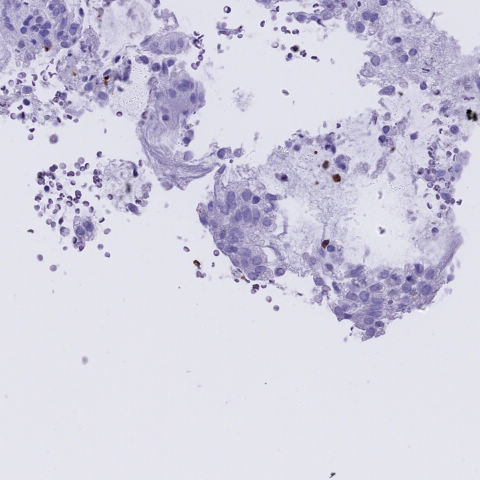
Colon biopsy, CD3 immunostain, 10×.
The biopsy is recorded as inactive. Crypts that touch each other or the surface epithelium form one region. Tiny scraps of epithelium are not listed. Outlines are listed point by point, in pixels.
Epithelium makes up about 15% of the tissue, in 4 regions, 1 cut by the border.
Epithelium:
0,0 0,75 13,58 30,61 44,57 51,61 77,44 81,19 75,0
194,39 190,35 168,28 165,31 146,35 140,46 146,52 156,56 176,56 187,53 194,45
189,76 174,78 150,94 147,123 157,138 175,131 182,121 205,103 204,89
217,184 198,212 201,222 231,263 250,279 274,279 281,270 276,205 243,185